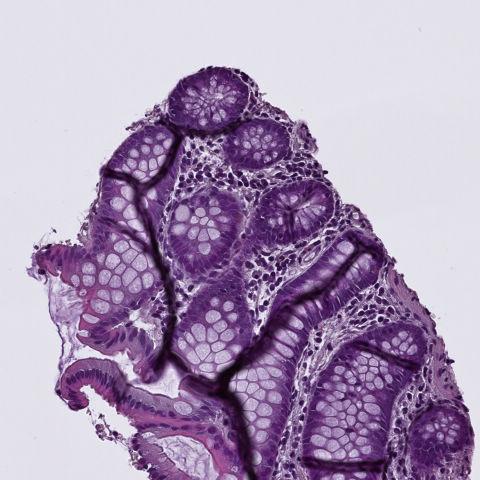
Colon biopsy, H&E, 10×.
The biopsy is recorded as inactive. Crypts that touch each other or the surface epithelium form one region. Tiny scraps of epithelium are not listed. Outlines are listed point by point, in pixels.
Epithelium:
208,67 183,79 168,99 167,114 128,138 103,168 101,198 86,239 41,245 34,261 40,279 58,278 75,298 78,340 106,356 78,360 65,372 60,392 72,410 89,405 87,386 135,428 137,462 151,479 199,479 174,470 162,448 149,441 175,435 203,444 216,479 270,479 291,412 298,364 312,332 377,281 386,254 355,230 341,235 278,292 255,338 245,263 265,248 313,236 335,208 333,192 317,181 278,186 261,200 252,231 230,268 193,299 176,323 176,297 159,251 158,227 178,176 184,135 224,136 223,154 240,170 273,167 291,149 282,125 270,119 240,120 249,91 232,69; excluding 185,393 182,394 180,392 177,397 171,398 167,395 163,395 159,393 150,393 141,388 134,387 133,384 134,383 143,383 144,384 155,383 166,372 166,370 169,367 172,367 175,370 179,378 178,388 180,390 183,390; excluding 109,357 119,352 121,353 125,352 131,360 138,357 139,361 136,364 134,364 133,370 139,376 139,378 133,382 128,381 126,377 119,370 118,364 114,360 110,359
215,188 205,187 183,198 168,217 170,248 180,267 193,276 216,268 229,257 241,229 238,200
420,328 378,326 332,357 312,388 302,435 310,479 379,479 395,403 428,352
446,404 429,406 415,418 410,429 410,467 424,477 440,472 473,442 474,432 468,418
Epithelium makes up about 70% of the tissue, in 4 regions, 2 cut by the border.